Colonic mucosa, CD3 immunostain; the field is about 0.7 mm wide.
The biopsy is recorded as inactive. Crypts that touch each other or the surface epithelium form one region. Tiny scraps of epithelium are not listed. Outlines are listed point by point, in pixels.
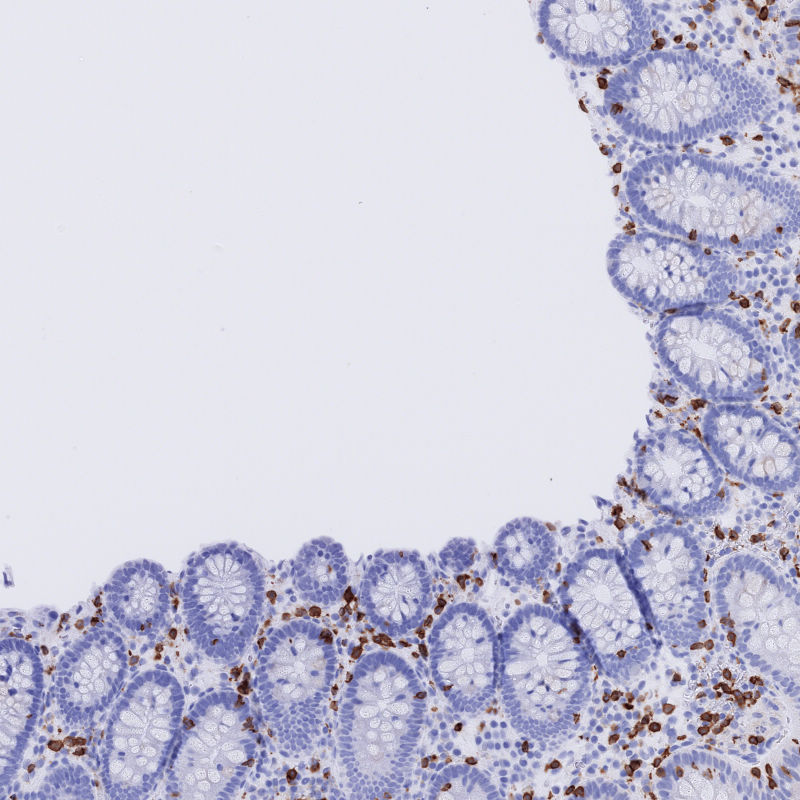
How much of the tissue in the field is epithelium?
About 60%.
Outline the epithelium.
(539, 4) (538, 36) (556, 56) (582, 70) (617, 71) (603, 88) (602, 109) (628, 137) (667, 147) (742, 133) (769, 117) (775, 95) (745, 65) (694, 49) (643, 55) (653, 33) (644, 0)
(797, 0) (782, 25) (781, 35) (787, 50) (799, 58) (799, 0)
(665, 154) (641, 161) (625, 182) (633, 210) (657, 232) (621, 233) (610, 244) (607, 272) (624, 297) (659, 316) (655, 349) (663, 366) (718, 402) (704, 419) (705, 445) (661, 429) (635, 449) (641, 498) (658, 511) (698, 519) (727, 502) (715, 458) (764, 492) (799, 487) (797, 441) (748, 404) (772, 375) (771, 354) (739, 318) (714, 308) (740, 282) (716, 251) (767, 253) (796, 238) (799, 184) (707, 156); excluding (684, 339) (699, 339) (701, 336) (705, 336) (708, 345) (716, 349) (716, 359) (713, 361) (699, 357) (688, 346) (688, 343) (685, 342)
(18, 638) (0, 641) (0, 799) (35, 735) (45, 694) (40, 653)
(111, 630) (88, 631) (62, 655) (56, 666) (54, 687) (57, 704) (72, 723) (91, 721) (105, 710) (123, 687) (128, 675) (129, 658) (124, 640)
(145, 559) (126, 563) (105, 585) (110, 611) (133, 633) (149, 633) (166, 624) (175, 596) (174, 586) (163, 568)
(234, 543) (210, 547) (192, 559) (181, 589) (191, 641) (219, 663) (233, 662) (246, 652) (267, 596) (265, 569)
(292, 621) (270, 633) (255, 667) (272, 736) (284, 751) (302, 753) (320, 734) (339, 657) (328, 630)
(321, 537) (304, 546) (292, 571) (296, 586) (305, 600) (334, 606) (343, 600) (352, 581) (352, 566) (340, 543) (329, 537)
(380, 550) (362, 577) (360, 602) (379, 629) (402, 635) (419, 627) (433, 600) (433, 578) (414, 551)
(700, 542) (664, 524) (624, 551) (581, 551) (558, 589) (559, 611) (528, 605) (502, 629) (475, 603) (451, 607) (429, 638) (436, 686) (454, 710) (471, 716) (500, 701) (514, 728) (548, 740) (556, 751) (579, 727) (595, 670) (615, 683) (630, 681) (647, 665) (656, 633) (678, 649) (701, 647) (707, 612)
(453, 536) (437, 552) (437, 560) (439, 565) (447, 572) (460, 575) (467, 572) (476, 563) (478, 549) (472, 538)
(523, 517) (509, 523) (500, 531) (494, 543) (493, 555) (503, 571) (512, 578) (526, 583) (539, 583) (548, 576) (558, 559) (556, 535) (547, 523) (532, 517)
(758, 555) (742, 552) (724, 561) (713, 601) (738, 653) (786, 700) (793, 735) (763, 770) (704, 749) (677, 752) (655, 770) (659, 799) (703, 799) (709, 784) (711, 799) (720, 792) (728, 799) (799, 799) (799, 586)
(95, 782) (88, 771) (77, 763) (67, 763) (54, 768) (37, 789) (21, 794) (19, 799) (97, 799)
(137, 676) (109, 717) (96, 766) (107, 799) (147, 799) (164, 775) (165, 799) (236, 799) (256, 759) (255, 712) (220, 691) (185, 716) (175, 677) (161, 670)
(395, 653) (369, 654) (348, 676) (337, 717) (337, 766) (346, 799) (397, 799) (410, 786) (427, 723) (427, 698) (414, 670)
(427, 799) (505, 799) (489, 775) (470, 763) (454, 763) (446, 767) (431, 783)
(565, 799) (633, 799) (615, 782) (603, 778) (597, 778) (582, 785) (573, 784) (566, 789)